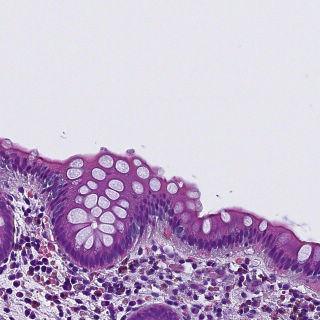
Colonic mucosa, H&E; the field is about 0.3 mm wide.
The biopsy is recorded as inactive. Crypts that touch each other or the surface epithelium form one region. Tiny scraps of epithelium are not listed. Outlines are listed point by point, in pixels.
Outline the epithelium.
0,192 0,266 8,257 15,239 15,219
0,138 0,169 35,188 58,245 82,267 110,267 136,244 161,236 207,257 254,253 272,270 319,292 319,243 234,207 203,214 193,184 166,178 136,155 103,148 55,160
129,319 181,319 174,310 159,304 147,306
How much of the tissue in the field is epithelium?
About 50%.